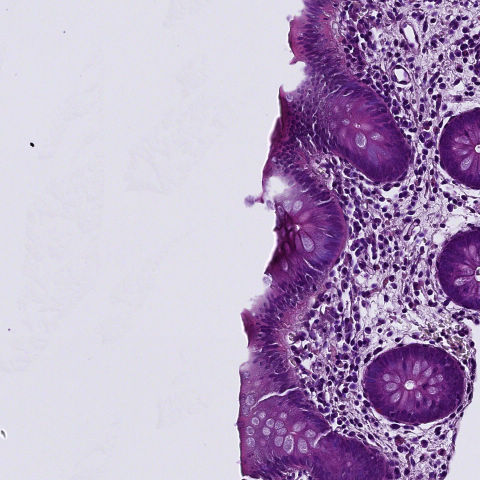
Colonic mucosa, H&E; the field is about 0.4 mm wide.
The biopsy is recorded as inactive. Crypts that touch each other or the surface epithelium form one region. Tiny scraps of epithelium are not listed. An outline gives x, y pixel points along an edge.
Epithelium makes up about 45% of the tissue, in 4 regions, 3 cut by the border.
Epithelium:
301,0 289,43 304,78 280,96 281,117 262,173 264,191 272,178 284,185 272,198 277,248 267,270 271,283 242,314 249,358 239,372 241,474 283,479 305,471 314,479 390,479 380,452 339,435 315,409 291,365 288,335 348,237 345,215 315,160 336,155 386,183 407,173 413,154 384,102 346,64 333,30 341,0
449,122 439,142 443,168 453,179 479,191 479,108
456,234 445,244 436,276 456,304 479,311 479,229
422,344 383,353 363,378 364,391 375,410 393,422 417,426 437,421 451,413 464,395 465,377 458,362 440,348